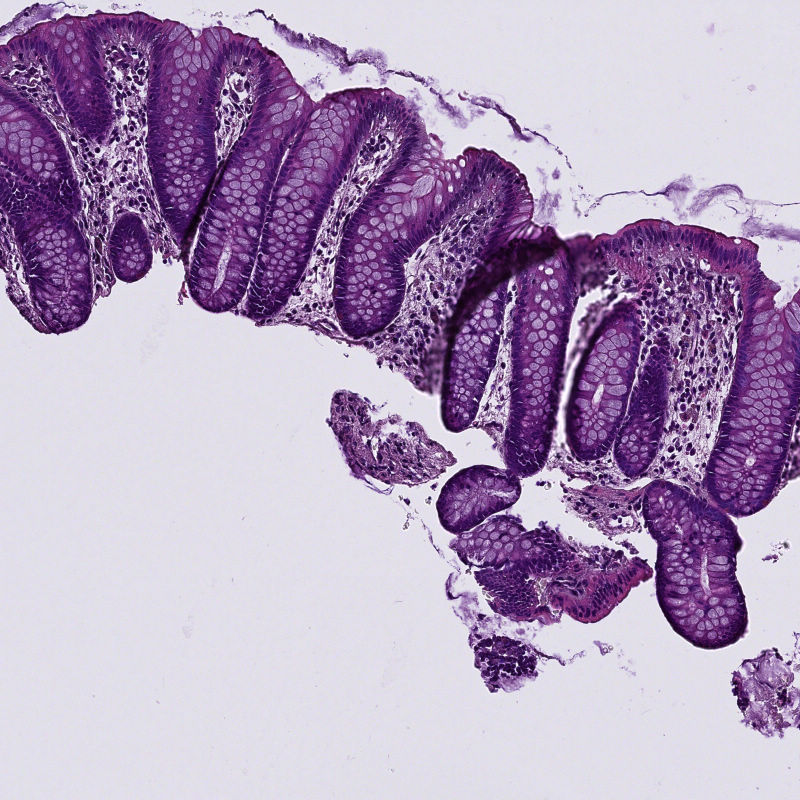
Colonic mucosa, H&E; the field is about 0.7 mm wide.
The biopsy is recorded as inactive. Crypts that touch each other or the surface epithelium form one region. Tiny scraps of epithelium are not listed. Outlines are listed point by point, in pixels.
Epithelium:
0,44 0,208 47,332 89,318 92,257 75,221 82,198 69,153 3,81 8,69 45,69 73,125 99,142 115,118 107,52 127,45 148,57 153,185 177,244 193,253 188,294 214,314 247,291 253,319 282,310 362,144 390,133 395,155 341,233 334,309 353,337 382,332 404,300 409,259 456,213 494,199 483,263 443,332 440,414 455,433 474,422 514,279 505,467 461,470 436,503 493,610 532,620 535,581 566,578 573,589 551,584 546,597 590,624 654,575 666,619 695,646 723,648 744,633 742,542 728,515 752,516 773,499 799,412 799,290 778,305 756,244 663,218 561,239 537,220 525,176 496,153 446,158 418,106 387,89 315,100 274,52 222,25 48,13; excluding 687,255 735,277 744,307 705,470 715,505 651,482 637,502 657,543 655,568 634,558 599,571 559,534 507,511 552,448 584,270 615,266 644,283; excluding 242,72 252,83 254,95 252,114 243,136 219,166 216,141 217,107 226,76 231,72
127,214 120,218 114,226 107,245 107,253 116,275 124,282 131,284 142,279 149,272 154,256 142,221 133,214
621,303 602,319 583,350 565,410 565,431 579,459 594,461 612,451 624,475 635,478 652,465 663,443 672,348 659,332 634,389 642,326 636,308
Epithelium makes up about 60% of the tissue, in 3 regions, 1 cut by the border.